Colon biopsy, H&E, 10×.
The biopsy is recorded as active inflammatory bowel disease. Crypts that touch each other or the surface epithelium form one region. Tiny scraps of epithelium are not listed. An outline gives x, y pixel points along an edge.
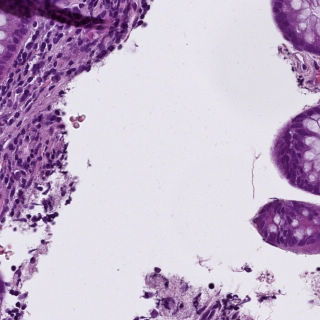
Epithelium:
(73, 0) (0, 0) (0, 83) (28, 37) (34, 18)
(272, 0) (272, 14) (284, 37) (297, 49) (319, 56) (319, 0)
(319, 105) (295, 117) (281, 131) (273, 149) (273, 159) (284, 178) (292, 186) (317, 196)
(258, 212) (254, 225) (266, 242) (295, 253) (319, 255) (318, 205) (276, 199)
Epithelium makes up about 25% of the tissue, in 4 regions, 4 cut by the border.